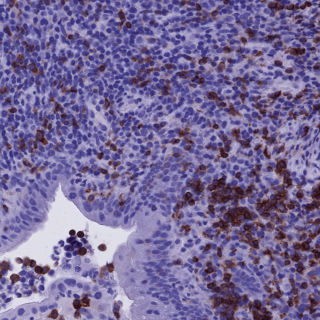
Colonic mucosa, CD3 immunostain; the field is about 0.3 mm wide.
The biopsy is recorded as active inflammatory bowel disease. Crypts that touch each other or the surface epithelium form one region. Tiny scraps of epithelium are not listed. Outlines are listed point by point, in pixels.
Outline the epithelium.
(214, 319) (178, 252) (181, 242) (174, 232) (174, 215) (191, 202) (194, 168) (181, 151) (156, 161) (135, 189) (121, 193) (94, 192) (78, 184) (68, 166) (59, 164) (29, 183) (2, 222) (0, 255) (15, 250) (41, 228) (59, 191) (92, 222) (129, 233) (113, 257) (120, 288) (129, 301) (125, 319)
(103, 292) (96, 286) (82, 279) (63, 280) (52, 286) (49, 290) (46, 302) (42, 304) (31, 304) (0, 315) (0, 319) (25, 319) (34, 315) (51, 313) (57, 307) (61, 294) (66, 291) (79, 290) (93, 299) (101, 299)
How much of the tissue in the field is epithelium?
About 15%.